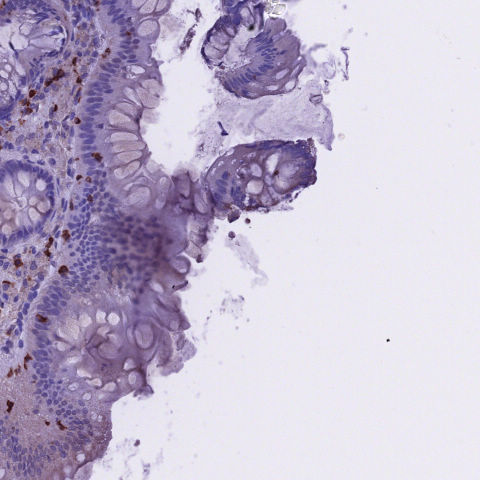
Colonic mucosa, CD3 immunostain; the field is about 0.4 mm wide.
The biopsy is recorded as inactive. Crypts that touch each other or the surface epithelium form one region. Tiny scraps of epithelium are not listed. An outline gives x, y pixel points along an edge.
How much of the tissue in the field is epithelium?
About 70%.
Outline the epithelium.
171,0 93,0 107,48 79,111 59,267 24,345 0,360 0,479 73,479 99,459 113,405 152,396 149,368 191,328 180,294 218,217 270,210 315,177 308,147 275,140 231,147 198,177 152,161 144,134
51,0 6,0 0,4 0,28 16,26 28,43 11,52 0,42 0,120 15,111 25,88 41,85 42,75 57,56 65,33 65,17
220,0 222,15 203,39 201,54 209,67 235,57 238,61 217,76 218,85 242,101 292,92 309,67 294,32 284,20 266,16 268,0
26,161 0,166 0,246 12,247 40,235 56,209 57,188 51,173